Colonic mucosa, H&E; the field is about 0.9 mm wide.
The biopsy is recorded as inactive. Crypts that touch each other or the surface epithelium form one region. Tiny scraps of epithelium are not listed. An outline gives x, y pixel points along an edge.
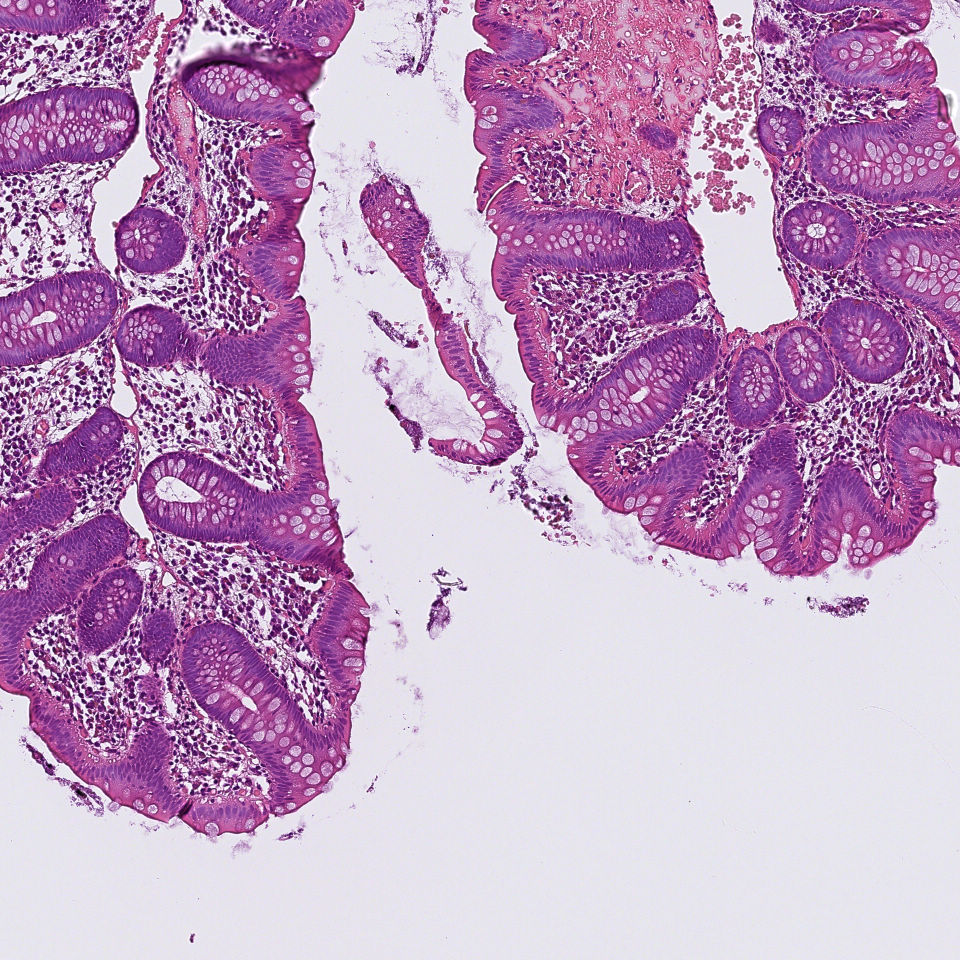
Epithelium makes up about 50% of the tissue, in 18 regions, 8 cut by the border.
Epithelium:
(136, 98) (115, 87) (69, 84) (0, 105) (0, 171) (25, 174) (119, 155) (139, 133)
(363, 0) (324, 0) (292, 12) (293, 0) (220, 0) (250, 25) (275, 32) (291, 54) (278, 62) (214, 53) (188, 64) (179, 77) (183, 91) (209, 115) (278, 133) (249, 164) (252, 183) (268, 206) (267, 223) (241, 255) (252, 284) (273, 304) (273, 315) (247, 335) (205, 338) (167, 308) (146, 304) (130, 311) (113, 335) (129, 362) (150, 368) (199, 365) (217, 381) (246, 392) (255, 388) (278, 406) (293, 467) (282, 490) (261, 490) (206, 457) (179, 450) (159, 455) (146, 467) (137, 501) (150, 523) (176, 537) (250, 543) (328, 577) (331, 593) (311, 643) (334, 693) (331, 716) (313, 726) (233, 626) (215, 621) (194, 627) (180, 654) (182, 678) (199, 706) (262, 762) (269, 783) (267, 796) (258, 801) (203, 802) (174, 782) (172, 743) (159, 723) (148, 721) (123, 756) (105, 758) (86, 745) (72, 716) (25, 668) (33, 627) (73, 601) (127, 552) (131, 531) (125, 521) (108, 513) (53, 538) (35, 560) (24, 588) (0, 590) (0, 688) (28, 699) (30, 726) (56, 760) (114, 802) (153, 820) (181, 821) (208, 836) (249, 834) (271, 816) (296, 812) (343, 769) (351, 746) (352, 706) (362, 684) (371, 621) (345, 561) (323, 445) (313, 416) (300, 401) (315, 369) (311, 319) (299, 293) (306, 245) (297, 224) (316, 174) (309, 146) (309, 92); excluding (156, 487) (161, 480) (166, 477) (171, 477) (181, 481) (196, 491) (201, 496) (201, 498) (198, 501) (192, 502) (181, 500) (170, 501) (161, 498) (157, 494)
(0, 32) (69, 34) (100, 21) (107, 5) (104, 0) (0, 0)
(475, 0) (473, 27) (487, 49) (466, 59) (464, 92) (474, 110) (475, 147) (484, 157) (476, 201) (497, 237) (492, 286) (514, 316) (535, 416) (543, 428) (567, 436) (575, 472) (607, 508) (635, 515) (662, 545) (714, 561) (752, 545) (770, 572) (790, 579) (818, 575) (843, 555) (851, 567) (869, 569) (909, 547) (936, 514) (935, 461) (959, 467) (959, 407) (951, 415) (906, 409) (888, 427) (888, 456) (902, 494) (898, 507) (885, 505) (848, 462) (829, 467) (820, 480) (806, 544) (798, 532) (805, 500) (798, 443) (785, 427) (757, 444) (726, 510) (702, 527) (687, 513) (708, 470) (704, 444) (684, 444) (637, 477) (616, 474) (616, 451) (657, 433) (713, 372) (720, 341) (696, 326) (671, 330) (634, 349) (591, 389) (566, 394) (555, 382) (544, 339) (550, 331) (530, 297) (530, 280) (548, 271) (671, 270) (693, 259) (702, 243) (678, 217) (650, 220) (595, 207) (536, 205) (517, 180) (515, 150) (528, 138) (554, 131) (565, 115) (549, 93) (515, 83) (509, 70) (542, 57) (551, 41) (505, 17) (502, 0)
(636, 129) (636, 134) (641, 142) (655, 151) (666, 153) (677, 147) (679, 135) (674, 128) (660, 122) (645, 121)
(787, 106) (766, 108) (758, 116) (753, 129) (764, 153) (776, 158) (790, 154) (800, 142) (805, 130) (802, 114)
(788, 0) (816, 14) (851, 7) (885, 11) (886, 20) (819, 40) (813, 47) (814, 67) (847, 89) (906, 91) (907, 104) (890, 120) (835, 124) (822, 131) (808, 149) (813, 176) (830, 191) (880, 205) (930, 203) (959, 210) (956, 133) (946, 97) (936, 85) (938, 67) (916, 39) (932, 17) (931, 0)
(135, 208) (116, 227) (114, 244) (118, 257) (130, 269) (149, 276) (177, 266) (184, 258) (188, 242) (181, 226) (159, 209)
(369, 183) (359, 194) (360, 217) (403, 276) (420, 290) (441, 363) (461, 386) (483, 423) (479, 440) (483, 452) (463, 438) (432, 439) (429, 444) (434, 452) (453, 461) (479, 467) (498, 466) (521, 448) (525, 435) (515, 414) (481, 380) (465, 332) (452, 313) (443, 310) (428, 285) (424, 248) (430, 223) (407, 189) (400, 189) (386, 178)
(784, 217) (782, 236) (791, 253) (803, 263) (830, 271) (844, 267) (854, 257) (859, 230) (846, 211) (807, 201)
(884, 232) (868, 244) (861, 259) (866, 275) (878, 288) (918, 308) (943, 329) (959, 364) (959, 219)
(116, 285) (101, 272) (80, 270) (0, 296) (0, 366) (37, 365) (86, 346) (116, 316)
(697, 288) (686, 280) (674, 280) (650, 292) (638, 303) (637, 312) (641, 318) (653, 325) (680, 320) (688, 315) (699, 301)
(819, 333) (797, 325) (780, 336) (773, 356) (756, 345) (744, 350) (735, 362) (726, 393) (726, 409) (734, 424) (750, 429) (768, 421) (783, 402) (784, 382) (808, 403) (831, 392) (836, 371)
(833, 303) (825, 312) (822, 327) (836, 358) (852, 376) (875, 385) (903, 369) (909, 339) (893, 315) (875, 303) (851, 297)
(119, 413) (101, 407) (49, 447) (39, 466) (48, 483) (0, 510) (0, 560) (26, 534) (51, 531) (72, 513) (76, 502) (62, 480) (92, 471) (118, 450) (127, 427)
(135, 570) (124, 567) (107, 573) (85, 597) (77, 620) (77, 636) (84, 651) (98, 654) (125, 635) (145, 588)
(164, 610) (155, 611) (143, 628) (144, 655) (150, 664) (162, 664) (175, 644) (177, 625) (172, 615)